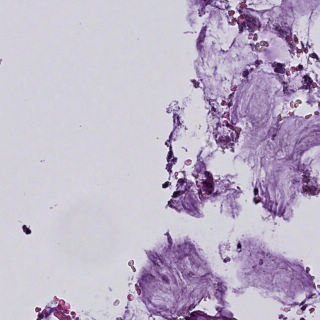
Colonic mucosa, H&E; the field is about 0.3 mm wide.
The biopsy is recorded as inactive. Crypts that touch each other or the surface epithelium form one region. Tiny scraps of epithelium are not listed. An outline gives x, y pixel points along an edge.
There is no epithelium in this field.